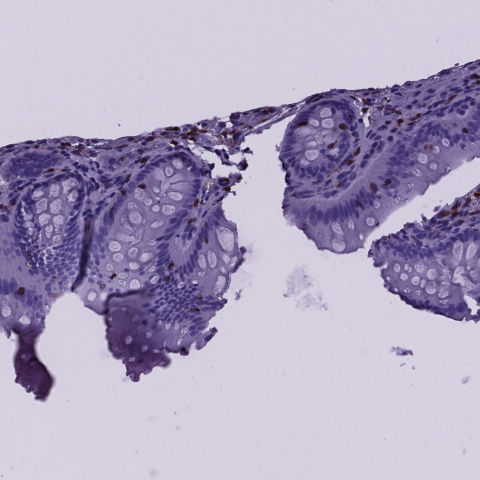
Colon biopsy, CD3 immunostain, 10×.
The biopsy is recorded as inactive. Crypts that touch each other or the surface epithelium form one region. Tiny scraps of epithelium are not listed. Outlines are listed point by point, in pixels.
Epithelium makes up about 65% of the tissue, in 5 regions, 4 cut by the border.
Epithelium:
(352, 105) (342, 100) (322, 99) (306, 107) (290, 123) (280, 145) (279, 157) (292, 177) (299, 181) (320, 181) (340, 167) (351, 148) (357, 115)
(479, 100) (466, 116) (430, 122) (395, 142) (340, 197) (289, 198) (287, 218) (322, 250) (336, 254) (357, 250) (393, 212) (462, 163) (479, 158)
(195, 156) (174, 151) (152, 160) (97, 223) (80, 220) (85, 182) (64, 171) (33, 184) (0, 225) (0, 331) (16, 338) (16, 380) (37, 398) (52, 378) (34, 349) (52, 304) (67, 293) (103, 319) (111, 352) (135, 380) (167, 365) (171, 354) (200, 349) (217, 331) (205, 330) (244, 251) (220, 205) (181, 248) (179, 232) (206, 175)
(61, 160) (51, 153) (26, 152) (12, 158) (3, 167) (1, 176) (7, 182) (32, 179) (59, 165)
(479, 307) (478, 228) (433, 245) (397, 233) (374, 244) (373, 263) (389, 290) (408, 305) (455, 321) (469, 318)